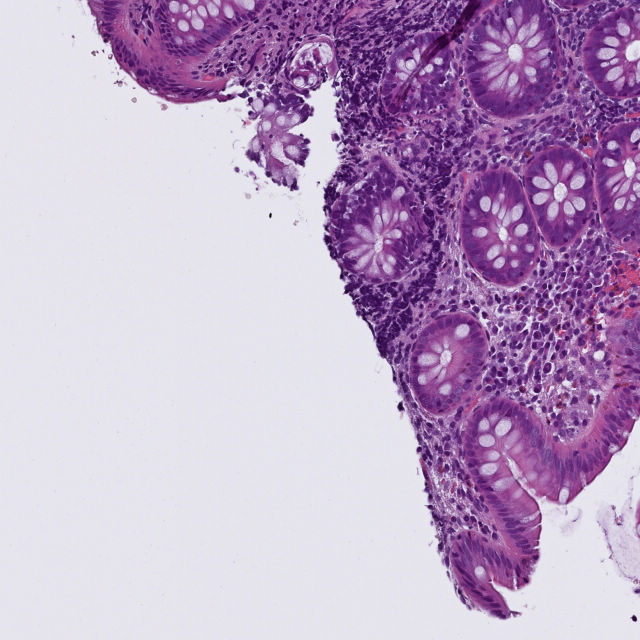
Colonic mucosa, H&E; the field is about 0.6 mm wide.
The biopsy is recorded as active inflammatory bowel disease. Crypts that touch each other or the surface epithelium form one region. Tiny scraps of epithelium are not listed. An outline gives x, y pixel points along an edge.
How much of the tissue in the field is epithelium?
About 50%.
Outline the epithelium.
86,0 101,38 121,69 144,89 179,105 209,100 224,103 234,98 224,94 228,82 225,78 200,82 191,69 235,31 254,20 268,2 157,0 153,13 154,40 145,43 127,27 131,0
322,35 303,38 278,79 255,83 248,112 258,124 245,156 274,184 291,192 300,188 298,168 306,166 311,143 291,130 308,120 312,111 306,100 333,75 338,63 334,46
444,36 437,33 417,36 389,60 381,81 381,94 386,107 396,117 435,115 453,95 458,66
639,121 602,138 595,176 578,152 557,147 527,168 523,183 505,170 477,177 459,218 470,264 490,282 522,283 540,250 539,231 552,246 570,244 584,231 596,196 607,231 626,247 639,247
464,0 470,17 484,14 463,54 473,97 488,115 501,119 533,112 549,96 562,62 553,18 540,0
636,5 628,6 604,20 592,31 584,48 584,64 588,74 603,92 615,99 639,95 639,54 636,49 632,59 626,54 627,48 639,41 639,6
375,157 343,192 330,222 343,267 356,280 381,285 405,274 433,237 436,223 416,188 390,163
466,314 440,317 414,345 410,383 421,405 436,415 459,405 483,371 486,336 480,323
639,310 606,333 615,383 586,436 562,443 538,417 504,399 483,404 469,420 463,458 505,544 465,532 447,556 467,595 496,618 510,611 499,589 524,587 541,558 536,499 571,502 625,447 639,419